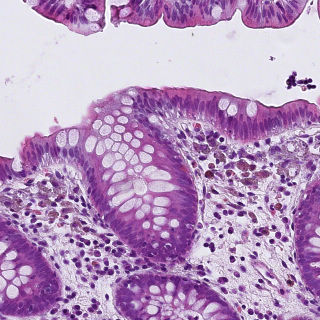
Colon biopsy, H&E, 10×.
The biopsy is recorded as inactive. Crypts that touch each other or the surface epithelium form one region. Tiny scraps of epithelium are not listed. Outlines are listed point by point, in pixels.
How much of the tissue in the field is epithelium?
About 55%.
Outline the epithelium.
(0, 184) (73, 168) (116, 235) (145, 257) (172, 260) (192, 249) (199, 196) (169, 126) (201, 119) (248, 143) (319, 128) (319, 97) (271, 106) (223, 91) (131, 86) (93, 105) (80, 124) (27, 138) (16, 157) (0, 155)
(22, 0) (39, 14) (80, 35) (96, 33) (106, 24) (106, 0) (74, 0) (71, 3) (67, 0)
(109, 7) (112, 22) (143, 27) (159, 20) (176, 29) (231, 20) (238, 10) (245, 26) (281, 29) (293, 24) (310, 0) (126, 0)
(0, 216) (0, 313) (22, 319) (42, 315) (59, 301) (61, 281) (40, 250)
(319, 176) (300, 197) (294, 219) (296, 261) (306, 286) (319, 299)
(114, 294) (116, 306) (128, 319) (240, 319) (208, 285) (179, 275) (134, 275)